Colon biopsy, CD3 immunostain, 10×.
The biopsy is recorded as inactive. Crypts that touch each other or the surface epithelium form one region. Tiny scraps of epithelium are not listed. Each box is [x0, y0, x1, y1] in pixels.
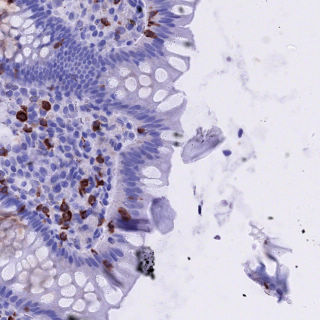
Epithelium:
[0, 0, 196, 319]
Epithelium makes up about 55% of the tissue, in 1 region, 1 cut by the border.